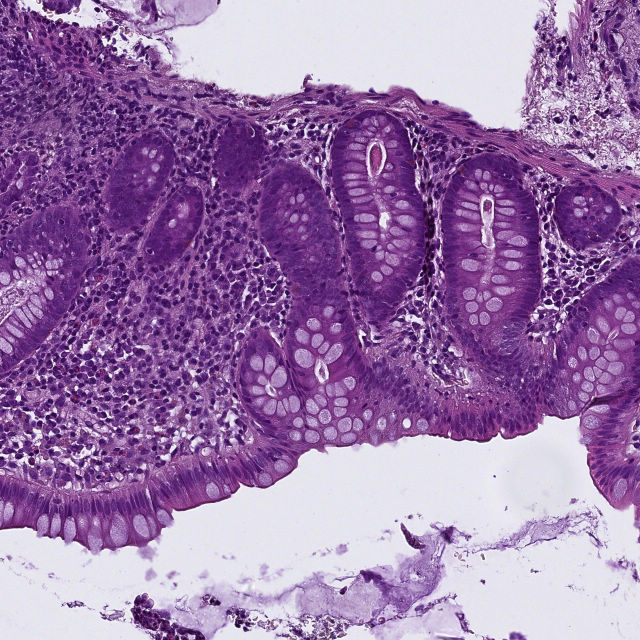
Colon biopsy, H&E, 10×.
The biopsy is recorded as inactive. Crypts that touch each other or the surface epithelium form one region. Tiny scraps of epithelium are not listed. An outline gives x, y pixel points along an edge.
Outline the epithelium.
231,119 219,140 216,168 223,186 239,191 257,176 267,146 262,131 254,123
371,106 339,128 330,159 354,284 369,319 379,326 392,318 418,278 429,247 429,221 406,128 386,110
69,207 33,216 0,242 0,293 11,288 22,299 0,325 0,376 48,337 81,286 90,237
639,259 625,262 576,302 550,342 534,344 527,327 543,283 535,200 515,161 495,153 465,161 441,208 444,306 451,332 489,393 460,402 412,368 399,349 380,359 362,351 342,292 328,200 307,170 288,164 263,182 260,235 293,292 285,345 253,332 237,377 259,437 184,458 116,489 51,490 0,475 0,531 27,528 90,551 141,548 160,536 174,511 222,501 241,486 271,487 312,449 417,436 483,443 528,434 545,417 577,417 592,479 613,507 633,507 639,543 639,456 631,450 639,416
32,153 9,153 0,157 0,222 13,200 30,188 37,175 39,162
156,132 137,137 111,172 105,194 107,220 119,231 145,221 172,170 174,148
196,188 179,188 160,211 144,246 144,255 149,262 157,265 174,262 191,244 205,214 204,199
572,183 557,197 555,219 561,238 573,249 582,251 611,237 621,221 621,210 612,194 601,186
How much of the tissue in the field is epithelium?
About 40%.